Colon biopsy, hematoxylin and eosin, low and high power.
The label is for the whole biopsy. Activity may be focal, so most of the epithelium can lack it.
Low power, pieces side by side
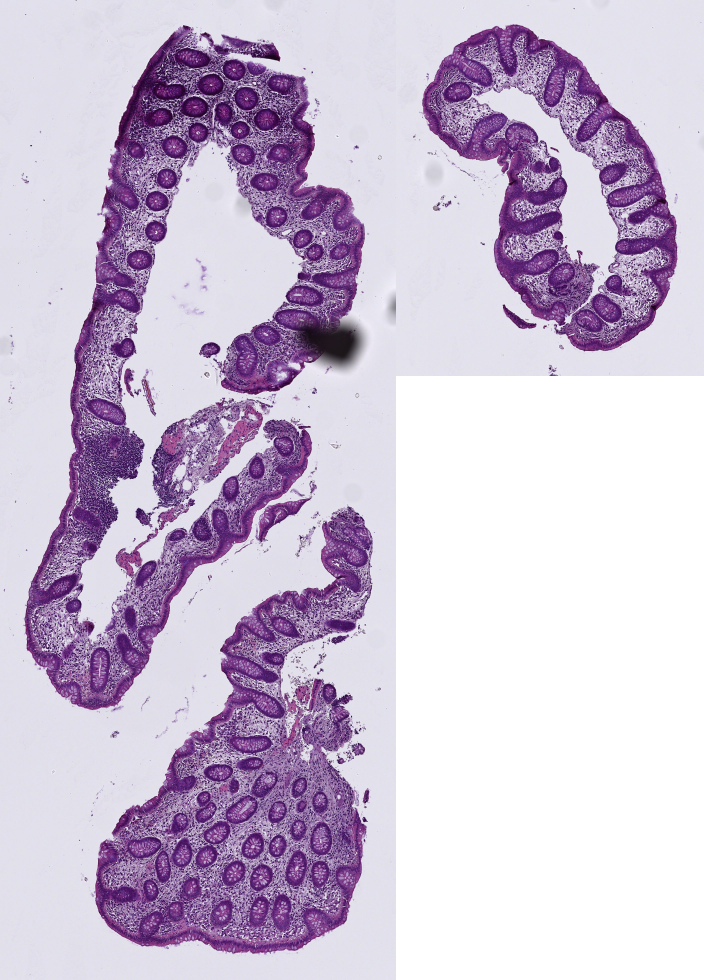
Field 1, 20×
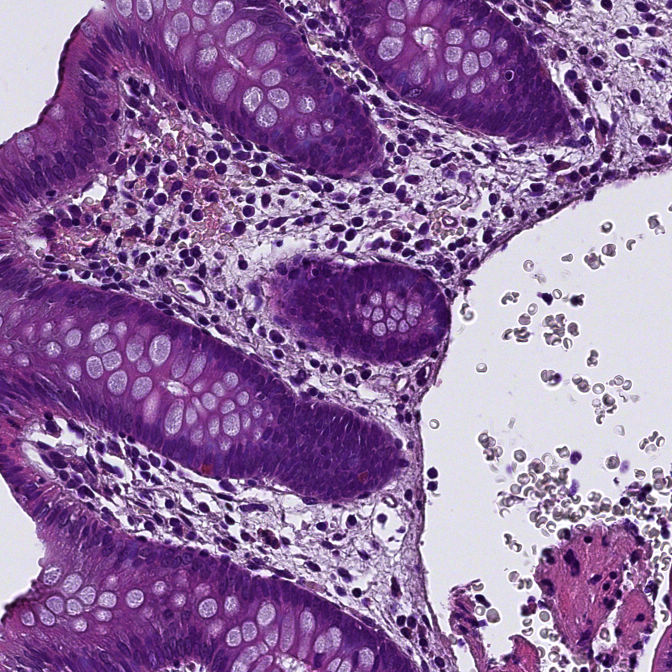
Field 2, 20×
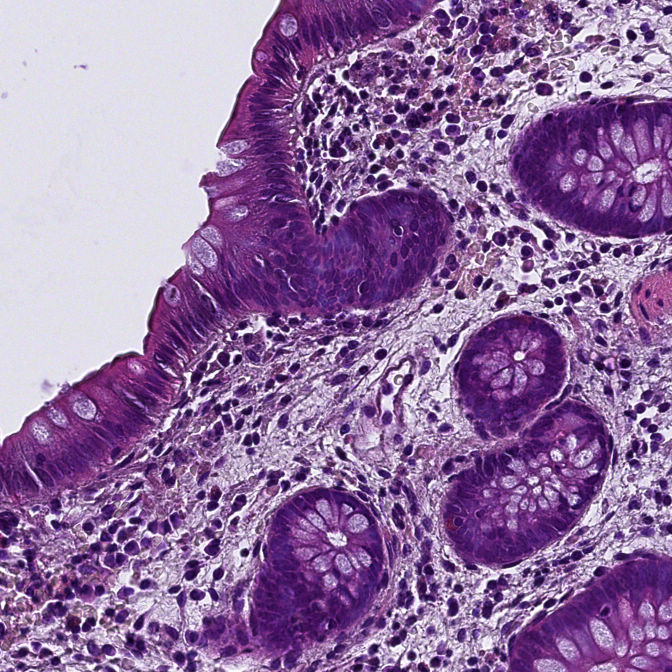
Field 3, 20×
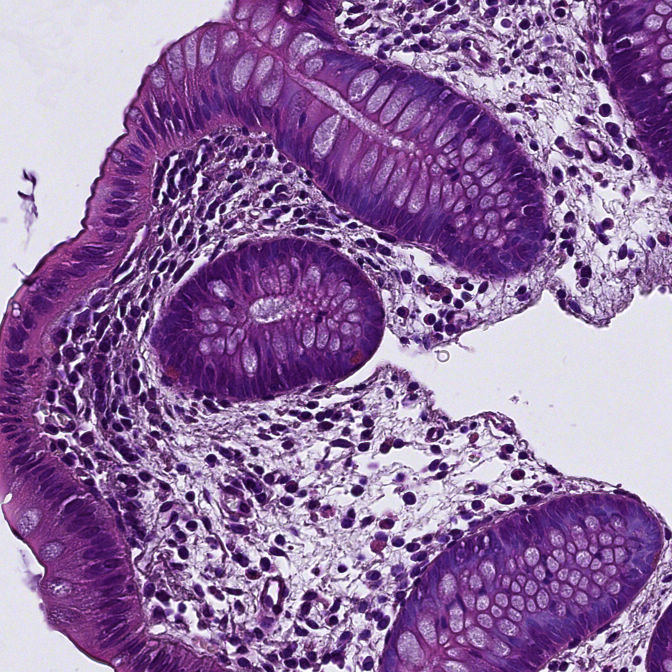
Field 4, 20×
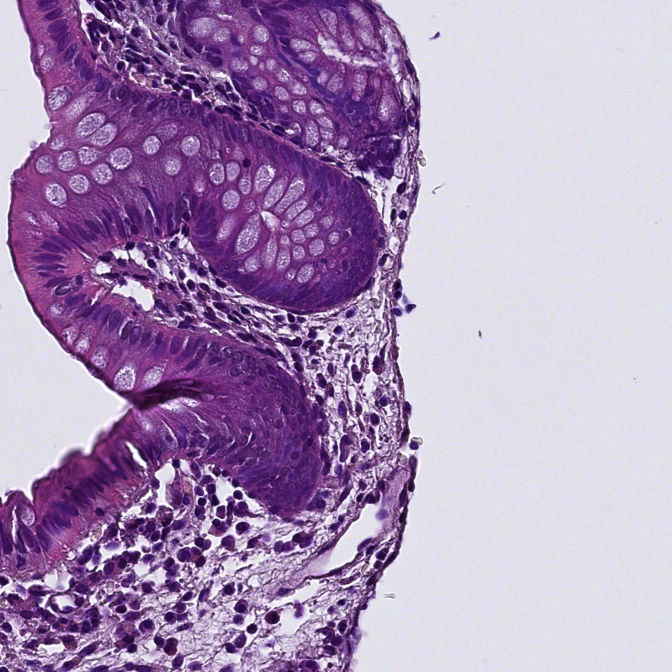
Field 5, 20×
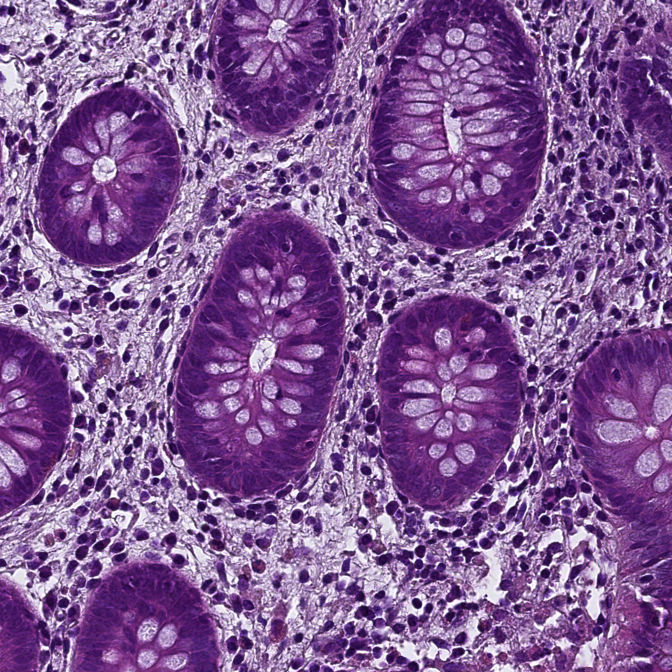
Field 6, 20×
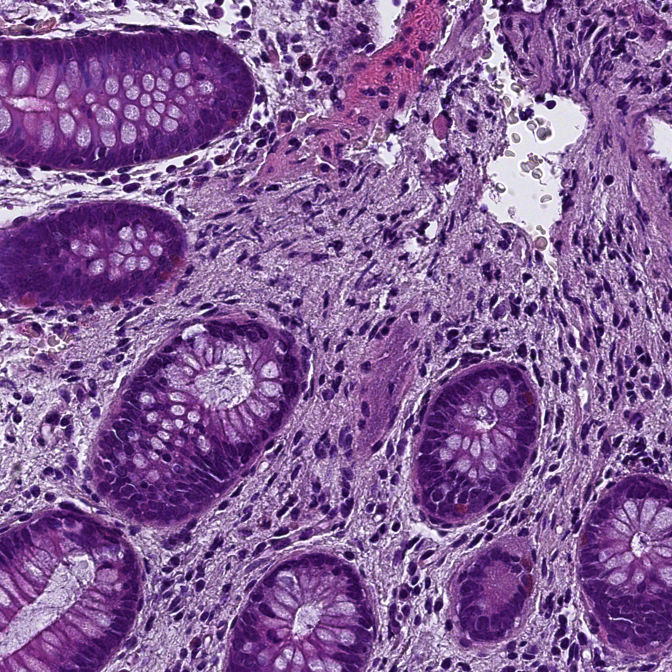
No active colitis: no neutrophils within the epithelium.